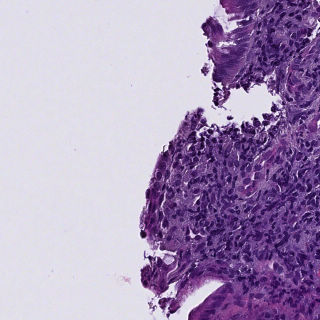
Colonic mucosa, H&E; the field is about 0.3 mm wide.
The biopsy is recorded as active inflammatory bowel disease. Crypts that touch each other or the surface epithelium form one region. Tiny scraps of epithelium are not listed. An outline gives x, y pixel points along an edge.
Epithelium:
258,0 221,0 228,21 235,25 232,29 213,17 202,25 208,57 214,65 213,79 219,84 233,78 250,47
149,256 148,263 140,271 140,281 145,288 156,293 164,313 168,316 176,313 197,289 216,282 218,287 190,312 188,319 217,319 222,304 232,293 233,284 226,270 216,265 196,267 193,258 183,251 179,251 171,263 160,256
244,319 300,319 294,312 281,307 268,307
Epithelium makes up about 15% of the tissue, in 3 regions, 3 cut by the border.